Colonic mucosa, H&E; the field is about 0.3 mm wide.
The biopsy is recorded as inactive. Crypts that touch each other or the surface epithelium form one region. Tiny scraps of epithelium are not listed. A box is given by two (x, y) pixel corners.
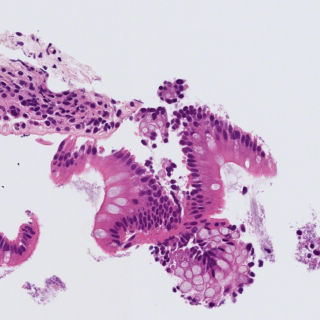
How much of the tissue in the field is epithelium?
About 55%.
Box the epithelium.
(50, 105)-(277, 309)
(157, 78)-(188, 105)
(0, 216)-(41, 268)